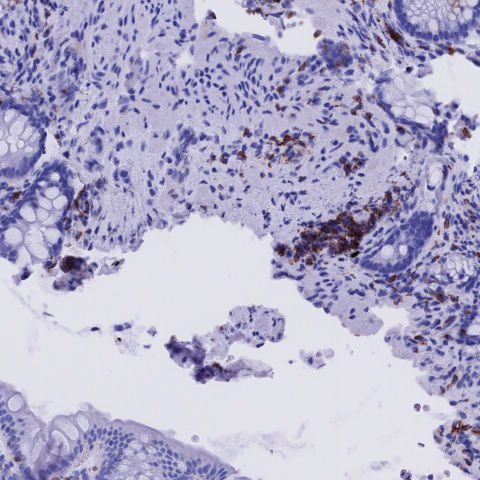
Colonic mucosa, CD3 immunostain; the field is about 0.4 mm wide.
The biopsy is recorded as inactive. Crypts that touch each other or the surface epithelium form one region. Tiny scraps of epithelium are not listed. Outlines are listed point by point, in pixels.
Epithelium:
0,98 0,180 20,180 46,152 47,133 28,106
317,43 317,53 323,60 332,66 347,67 351,64 351,54 341,45 330,39 322,39
383,71 374,83 378,105 395,123 425,134 429,150 438,153 446,138 449,119 458,111 459,101 452,98 441,102 409,75 397,69
401,27 415,38 428,42 455,44 479,23 479,0 394,0
63,162 47,163 35,179 26,184 21,199 0,221 0,254 12,263 17,261 31,225 39,226 48,251 42,262 44,265 58,258 65,241 71,237 74,186 71,170
433,220 429,215 415,215 408,222 372,243 364,252 361,265 367,270 385,276 404,270 418,257 432,237
0,380 0,437 22,479 51,479 92,456 98,460 94,479 251,479 173,432 110,420 96,409 45,422 21,392
472,312 464,318 456,343 461,350 473,357 479,357 479,312
Epithelium makes up about 20% of the tissue, in 8 regions, 5 cut by the border.